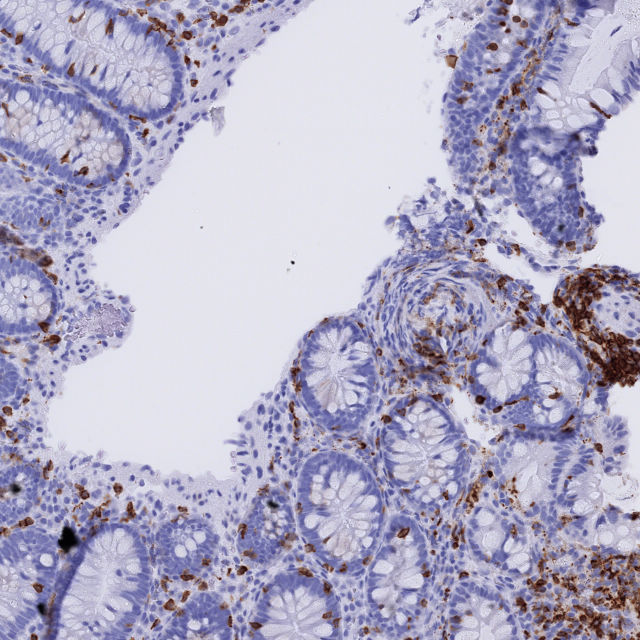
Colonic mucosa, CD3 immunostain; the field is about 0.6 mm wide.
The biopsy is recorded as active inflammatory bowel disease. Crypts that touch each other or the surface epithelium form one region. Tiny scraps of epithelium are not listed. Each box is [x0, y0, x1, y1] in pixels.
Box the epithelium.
[0, 77, 133, 190]
[0, 0, 187, 122]
[442, 0, 553, 185]
[510, 0, 639, 252]
[0, 254, 61, 337]
[0, 162, 61, 233]
[0, 355, 22, 404]
[292, 315, 381, 434]
[467, 316, 639, 559]
[0, 459, 46, 524]
[237, 450, 433, 639]
[379, 393, 473, 516]
[465, 504, 543, 581]
[0, 521, 154, 639]
[156, 513, 221, 581]
[157, 592, 234, 639]
[247, 570, 343, 639]
[447, 580, 523, 639]
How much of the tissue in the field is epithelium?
About 55%.